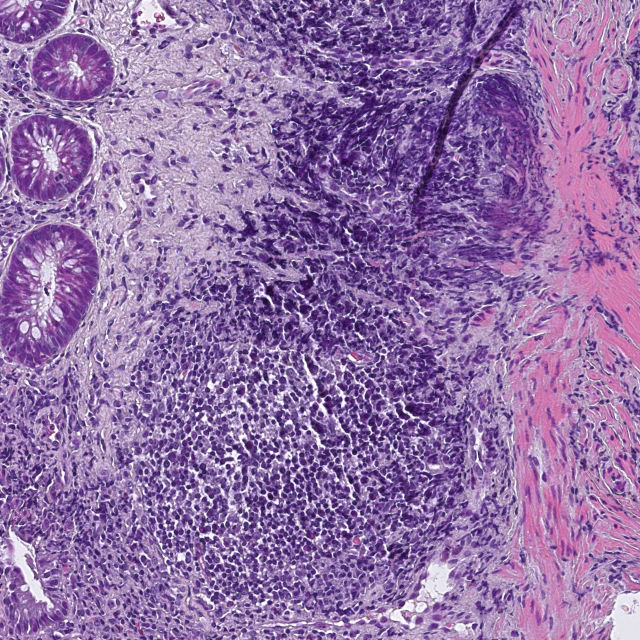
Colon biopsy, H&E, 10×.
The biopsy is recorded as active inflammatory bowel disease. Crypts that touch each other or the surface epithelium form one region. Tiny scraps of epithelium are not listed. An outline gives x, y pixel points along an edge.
Epithelium:
(0, 33) (18, 44) (32, 43) (61, 24) (71, 0) (0, 0)
(34, 115) (12, 133) (12, 176) (31, 198) (44, 202) (65, 198) (87, 177) (94, 159) (92, 142) (86, 131) (70, 120)
(33, 61) (32, 76) (37, 85) (50, 96) (65, 101) (83, 102) (98, 97) (109, 89) (115, 77) (115, 66) (109, 53) (85, 35) (58, 37)
(73, 226) (51, 224) (29, 233) (14, 250) (3, 281) (1, 345) (27, 367) (42, 365) (69, 344) (98, 286) (95, 245)
(24, 527) (15, 534) (33, 544) (37, 577) (47, 600) (37, 600) (18, 567) (9, 566) (4, 571) (7, 584) (3, 606) (8, 622) (16, 631) (30, 635) (62, 622) (70, 607) (60, 587) (62, 575) (55, 567) (54, 556) (36, 544) (36, 531)
Epithelium makes up about 5% of the tissue, in 5 regions, 2 cut by the border.